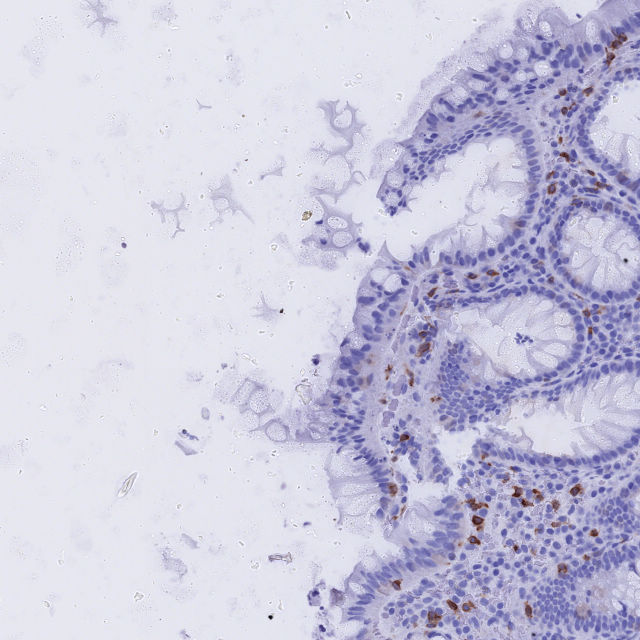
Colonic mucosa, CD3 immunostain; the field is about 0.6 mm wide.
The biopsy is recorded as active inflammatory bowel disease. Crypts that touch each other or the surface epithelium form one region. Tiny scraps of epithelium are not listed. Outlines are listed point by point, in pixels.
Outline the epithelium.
639,0 605,0 596,10 577,18 556,6 536,12 528,9 516,18 509,34 484,50 475,50 476,61 461,68 430,100 406,138 392,143 396,157 381,175 375,195 391,218 410,212 409,204 418,199 414,190 431,180 437,183 451,170 447,162 464,157 476,144 488,150 499,140 511,143 504,159 507,168 520,172 521,178 502,179 502,164 496,162 486,168 478,185 483,194 501,189 518,196 516,211 500,214 493,221 498,230 483,226 473,235 454,225 411,244 410,252 402,258 384,243 357,287 351,327 339,344 328,377 307,394 303,407 289,409 265,426 288,442 323,447 323,469 338,522 343,524 349,502 363,500 364,512 377,523 384,540 397,549 388,549 383,555 374,551 368,563 361,560 339,587 329,589 328,605 339,610 338,624 355,624 341,639 459,639 436,628 419,628 402,637 388,635 383,628 382,611 394,594 459,559 468,520 463,500 450,483 454,471 434,438 421,438 410,463 422,482 441,488 440,495 412,501 401,494 375,429 385,380 381,368 423,275 437,269 468,271 492,263 527,235 546,178 546,149 536,123 537,108 566,77 639,38
622,65 600,80 571,133 588,161 639,199 639,152 636,159 630,155 627,144 630,136 625,134 615,145 597,145 592,136 609,120 602,113 609,100 620,89 627,90 632,83 639,82 639,66
354,176 340,188 333,181 329,185 317,188 314,191 313,196 322,210 322,215 315,222 313,234 305,240 307,243 313,243 324,252 338,253 343,256 355,249 358,249 364,255 371,253 373,247 369,241 361,238 360,226 353,220 352,213 340,211 335,207 340,198 352,186 359,184 358,179
576,197 548,236 552,267 592,300 616,303 639,292 639,222 603,197; excluding 592,222 606,229 606,233 600,244 600,253 597,253 592,245 586,244 580,237 580,234 582,232 586,232 588,225
430,305 434,353 422,405 450,435 477,434 476,460 594,470 639,446 638,359 553,383 587,344 583,315 565,296 523,284; excluding 602,414 600,418 592,422 589,430 583,427 578,429 582,442 578,444 573,441 570,444 570,453 537,451 533,448 533,438 524,429 521,428 515,433 505,428 514,418 512,411 515,408 526,411 528,418 538,412 551,415 559,413 563,417 569,413 575,422 580,422 583,405 587,402; excluding 482,320 488,321 494,327 500,327 510,316 514,317 519,326 512,341 519,349 525,364 517,370 505,363 498,363 478,342 476,334
639,472 585,519 637,540 562,562 545,574 522,605 528,623 569,638 639,632
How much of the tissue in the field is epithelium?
About 60%.